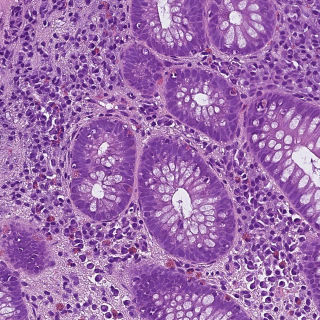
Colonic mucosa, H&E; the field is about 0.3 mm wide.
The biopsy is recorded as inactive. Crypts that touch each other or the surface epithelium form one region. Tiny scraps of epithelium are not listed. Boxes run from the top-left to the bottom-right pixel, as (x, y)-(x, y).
Epithelium:
(70, 118)-(237, 264)
(122, 0)-(277, 95)
(164, 67)-(242, 141)
(244, 91)-(319, 232)
(0, 221)-(54, 277)
(301, 238)-(319, 313)
(0, 264)-(31, 319)
(128, 262)-(251, 319)
Epithelium makes up about 45% of the tissue, in 8 regions, 6 cut by the border.